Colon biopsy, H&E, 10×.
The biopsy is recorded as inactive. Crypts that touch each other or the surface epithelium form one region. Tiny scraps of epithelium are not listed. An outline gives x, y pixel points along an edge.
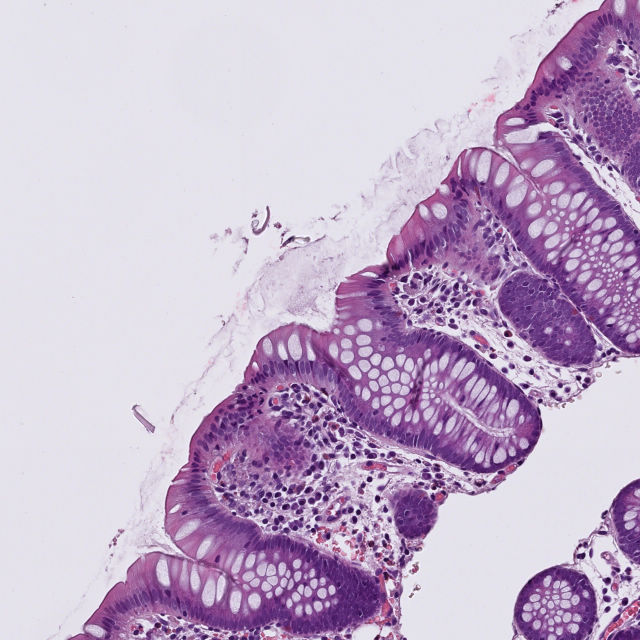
Epithelium makes up about 65% of the tissue, in 4 regions, 3 cut by the border.
Epithelium:
639,0 606,0 574,25 524,97 498,118 493,146 464,151 390,241 385,260 339,285 327,330 290,323 259,341 242,382 196,430 168,490 164,526 179,551 136,561 69,639 123,639 133,622 152,615 235,632 276,625 306,638 356,628 381,611 387,596 368,572 298,538 266,534 215,496 213,473 230,455 259,469 304,466 309,442 267,413 276,387 329,390 379,440 480,475 533,451 543,429 538,408 458,339 408,327 392,295 401,275 422,268 481,280 495,273 479,236 479,204 570,299 527,272 511,277 498,301 524,340 560,365 589,364 597,343 579,308 614,345 639,356 639,229 564,138 537,127 551,110 567,109 639,196 639,103 604,65 613,43 639,55
396,492 391,498 396,529 411,540 424,537 433,528 438,515 434,503 420,490 404,489
639,479 626,486 612,504 612,522 618,546 631,561 638,565
532,578 519,593 514,620 525,638 585,639 598,617 597,595 586,576 555,566